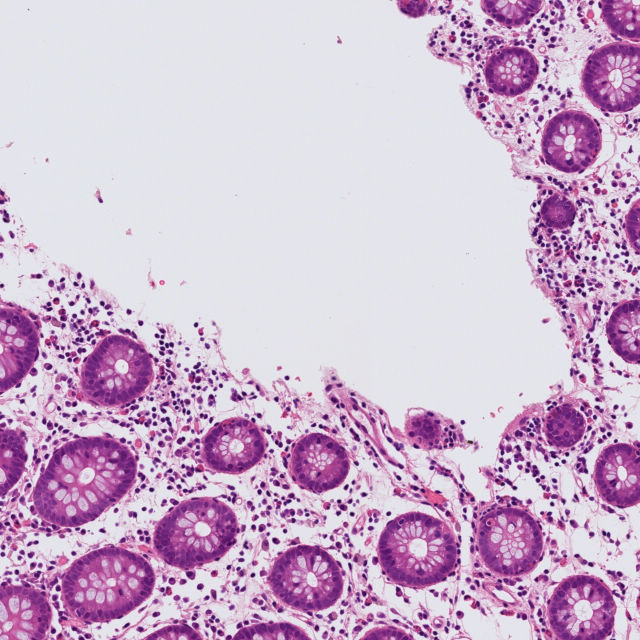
Colon biopsy, H&E, 10×.
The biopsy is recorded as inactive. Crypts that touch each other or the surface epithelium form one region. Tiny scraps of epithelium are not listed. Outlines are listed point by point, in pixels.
Epithelium:
481,6 500,24 516,28 527,24 540,11 544,0 481,0
504,47 488,60 485,78 493,91 513,98 531,89 540,67 535,57 525,49
564,111 553,118 545,128 541,149 545,160 553,168 568,174 577,174 596,161 603,140 598,127 587,114 581,111
631,44 606,45 586,61 581,77 583,91 604,111 618,114 639,105 639,47
601,0 602,16 608,27 623,37 638,40 639,0
554,195 543,204 542,218 547,226 561,230 569,227 574,222 577,211 567,198
638,200 632,206 626,217 625,231 628,237 628,242 635,250 639,252 639,200
0,308 0,394 22,381 40,351 33,323 21,312
142,344 113,335 94,350 81,374 83,395 89,403 112,408 133,401 146,390 154,370
623,302 615,309 606,325 606,335 611,347 622,359 638,364 639,299
11,430 0,430 0,498 18,482 28,458 25,442
129,450 101,436 83,437 60,448 33,491 37,513 63,527 95,520 135,483 137,463
214,498 185,501 157,525 155,552 169,565 184,570 219,559 235,544 237,518
241,418 218,423 203,441 204,460 220,473 240,474 256,466 264,456 267,444 260,430
311,434 295,446 291,458 292,474 302,487 321,494 344,482 350,470 347,451 336,440 325,434
413,511 388,523 378,542 381,567 393,581 422,589 443,581 455,568 459,555 454,534 443,521
407,420 403,426 403,432 411,445 426,452 434,450 440,445 444,433 436,418 429,414 419,414
496,507 480,520 477,540 481,558 490,570 502,576 525,575 542,559 541,527 524,509
566,404 557,407 545,422 545,435 549,443 560,449 575,445 582,438 586,428 582,415 575,408
615,444 607,447 596,461 594,481 604,500 627,508 639,503 639,449 628,444
2,586 0,639 45,639 53,612 44,594 25,585
143,557 115,546 84,555 62,579 65,605 86,623 124,617 144,603 155,586 155,573
204,639 197,631 186,624 163,627 145,639
233,639 310,639 310,638 302,629 291,623 269,622 265,624 256,624 242,629
281,555 274,562 268,583 283,603 300,611 317,612 339,599 344,575 328,552 318,546 301,545
361,639 414,639 404,631 392,626 376,628
564,580 555,590 548,607 549,623 560,639 608,637 614,628 617,612 608,587 600,579 590,575 575,575
Epithelium makes up about 30% of the tissue, in 27 regions, 13 cut by the border.